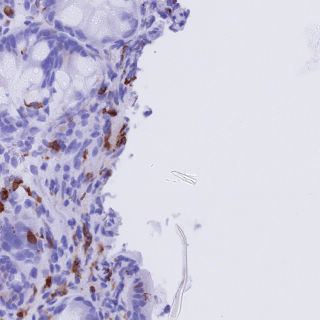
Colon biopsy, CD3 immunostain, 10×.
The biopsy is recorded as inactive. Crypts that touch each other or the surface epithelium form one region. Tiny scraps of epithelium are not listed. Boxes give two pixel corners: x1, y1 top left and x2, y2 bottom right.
Epithelium:
x1=0 y1=0 x2=139 y2=135
x1=0 y1=220 x2=43 y2=300
x1=116 y1=254 x2=158 y2=319
x1=37 y1=295 x2=101 y2=319
Epithelium makes up about 35% of the tissue, in 4 regions, 4 cut by the border.